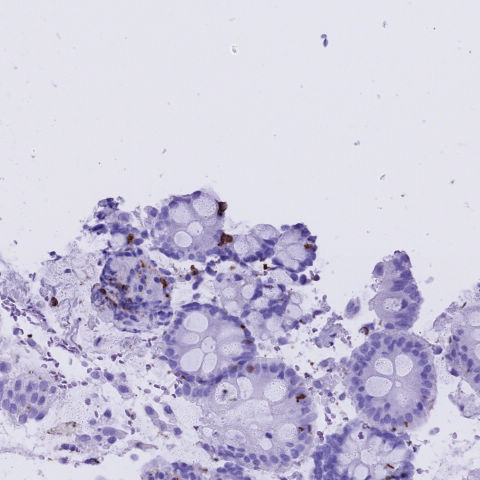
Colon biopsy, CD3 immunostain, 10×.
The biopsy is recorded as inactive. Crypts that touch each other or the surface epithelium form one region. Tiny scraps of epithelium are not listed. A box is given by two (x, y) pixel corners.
Epithelium:
(90, 189)-(440, 479)
(0, 358)-(62, 423)
(430, 303)-(479, 398)
Epithelium makes up about 60% of the tissue, in 3 regions, 3 cut by the border.